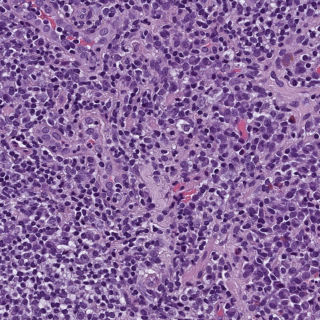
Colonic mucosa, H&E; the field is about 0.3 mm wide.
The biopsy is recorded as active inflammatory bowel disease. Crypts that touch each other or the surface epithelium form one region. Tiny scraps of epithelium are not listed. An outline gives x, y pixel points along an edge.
There is no epithelium in this field.